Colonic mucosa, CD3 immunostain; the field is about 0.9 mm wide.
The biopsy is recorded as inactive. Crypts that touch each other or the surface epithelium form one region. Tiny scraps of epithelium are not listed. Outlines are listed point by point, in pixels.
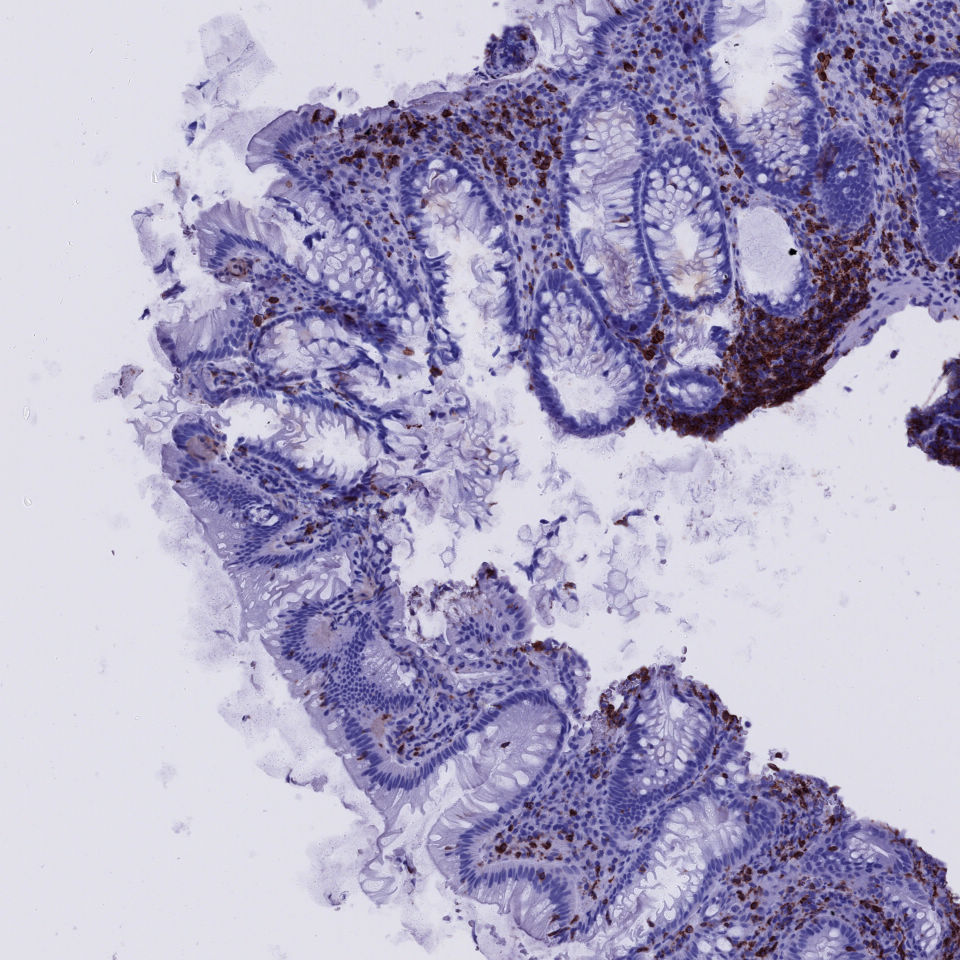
Epithelium makes up about 55% of the tissue, in 9 regions, 6 cut by the border.
Epithelium:
281,113 251,137 245,156 252,173 271,167 277,176 259,205 227,200 199,214 198,265 220,282 241,253 256,254 353,313 308,309 265,323 248,290 226,287 212,308 194,311 186,303 177,319 161,320 155,339 192,408 160,446 160,469 221,562 241,633 258,638 313,729 382,819 365,867 388,864 390,873 362,880 361,888 385,903 397,874 413,870 416,844 404,837 403,813 426,820 454,796 430,826 424,849 440,887 457,898 495,908 546,948 583,948 579,959 736,959 753,925 718,877 744,864 780,823 775,806 746,797 759,777 741,727 702,782 659,812 636,856 584,915 576,882 561,868 482,859 484,841 551,772 567,711 585,706 586,660 530,640 536,615 551,623 554,608 578,606 569,586 546,587 565,567 550,539 525,569 534,607 485,564 472,591 444,606 449,643 441,633 421,648 407,636 393,560 395,521 381,510 344,521 311,546 277,550 298,515 219,461 224,429 232,425 225,412 261,406 272,414 272,431 244,437 239,447 349,497 384,466 392,470 394,490 412,496 429,519 442,512 454,520 464,512 478,529 490,518 496,484 516,466 508,449 493,445 492,432 468,438 462,429 446,439 459,444 458,466 404,486 401,466 422,463 444,437 422,413 422,398 392,382 422,371 414,356 423,341 429,362 448,367 460,356 448,319 451,253 439,249 437,231 454,239 468,233 485,249 469,261 473,302 485,321 497,322 504,358 517,357 517,259 506,215 483,181 448,155 422,155 402,170 398,207 420,257 428,306 365,225 296,161 319,136 361,129 390,109 342,118 333,107 306,103; excluding 515,690 514,694 486,711 451,744 418,765 399,765 385,750 382,741 383,723 415,706 424,685 426,669 442,688 454,694 468,694 490,688; excluding 377,598 377,600 369,607 354,612 340,623 338,623 332,617 324,615 325,611 332,605 341,605 350,601 366,600 372,596; excluding 308,447 315,439 324,439 326,431 330,432 339,428 346,437 354,437 359,442 360,453 365,464 360,468 350,470 345,465 338,466 334,459 328,458 322,451 310,457; excluding 202,366 209,363 226,362 236,357 246,357 260,371 264,381 259,385 245,384 242,386 216,387 209,372 203,369
615,82 577,101 556,181 557,222 592,295 570,273 548,272 526,348 529,385 557,439 595,439 635,422 645,379 607,323 644,333 662,292 681,315 662,349 661,400 687,418 712,414 724,400 717,376 683,360 729,355 723,328 706,322 733,287 728,211 691,146 656,150 643,104; excluding 555,383 570,375 581,379 593,378 611,393 611,398 606,405 594,411 581,409 573,413 566,408
545,74 564,83 593,77 605,64 614,33 658,0 554,0 538,24 540,41 551,45
707,0 704,32 695,49 705,99 752,186 797,200 807,196 819,182 826,215 832,224 844,230 866,225 874,211 872,150 854,133 840,127 829,133 821,147 818,145 822,101 813,80 812,62 824,37 823,0 803,0 790,30 791,43 776,48 778,66 784,69 782,80 769,92 762,107 747,116 736,108 730,92 730,74 719,64 719,55 712,49 746,28 756,15 735,0
955,63 933,65 915,81 904,124 920,186 923,236 931,254 942,260 959,246 959,65
805,255 800,253 794,259 789,284 781,292 758,291 753,299 774,313 794,315 809,300 812,266
670,676 646,676 628,715 626,748 610,776 605,830 619,839 632,835 650,807 690,782 716,742 718,728 707,709
800,858 804,873 856,884 891,908 923,957 942,948 945,916 917,882 910,846 898,829 867,820 847,823
783,958 869,959 857,930 838,918 825,915 813,918 787,944